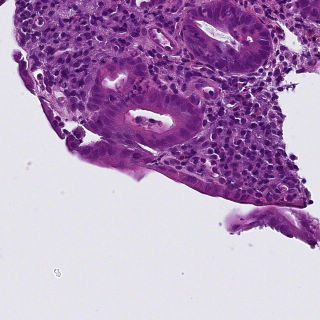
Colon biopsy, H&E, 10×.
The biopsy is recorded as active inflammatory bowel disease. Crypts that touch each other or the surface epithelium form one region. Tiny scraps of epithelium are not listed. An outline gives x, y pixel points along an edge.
Epithelium:
39,98 54,131 66,141 71,152 85,161 114,169 137,181 149,172 156,172 205,195 251,205 253,208 247,214 234,214 226,219 226,229 232,235 268,227 312,248 319,242 319,220 304,211 307,203 303,199 256,198 224,183 205,182 155,162 153,151 190,139 199,132 203,117 188,99 153,88 142,59 131,55 116,57 97,69 90,97 94,115 88,129 98,138 89,143 84,141 83,129 67,131 61,118 48,106 46,97
186,13 182,37 191,53 209,66 243,74 261,66 273,51 262,20 228,0 204,3
Epithelium makes up about 35% of the tissue, in 2 regions, 2 cut by the border.